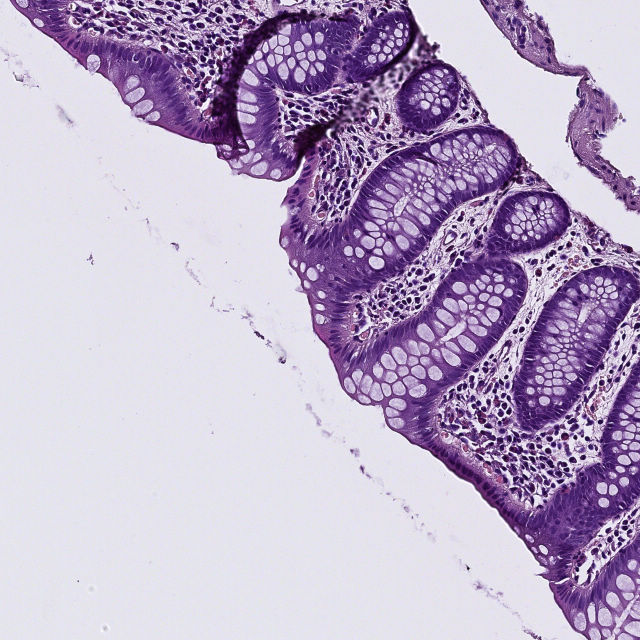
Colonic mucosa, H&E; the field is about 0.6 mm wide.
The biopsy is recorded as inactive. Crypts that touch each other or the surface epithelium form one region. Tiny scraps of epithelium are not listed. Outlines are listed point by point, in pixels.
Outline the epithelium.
(9, 0) (85, 69) (108, 80) (148, 124) (212, 145) (241, 175) (277, 183) (298, 176) (283, 199) (287, 219) (279, 240) (344, 391) (379, 407) (392, 430) (474, 487) (544, 569) (555, 603) (577, 633) (639, 639) (639, 533) (592, 583) (581, 584) (575, 575) (588, 543) (639, 499) (639, 359) (606, 419) (600, 461) (539, 506) (517, 498) (438, 426) (438, 401) (495, 347) (523, 306) (529, 281) (514, 258) (566, 233) (572, 221) (567, 202) (541, 190) (510, 196) (482, 254) (445, 278) (416, 316) (362, 341) (353, 332) (355, 297) (400, 275) (462, 205) (505, 188) (522, 162) (518, 148) (502, 130) (472, 126) (400, 150) (366, 179) (345, 219) (328, 225) (315, 219) (310, 201) (319, 136) (313, 129) (292, 141) (281, 134) (277, 88) (310, 96) (326, 91) (341, 70) (357, 82) (382, 76) (413, 49) (420, 33) (413, 15) (379, 17) (347, 56) (360, 29) (356, 16) (320, 19) (282, 11) (246, 37) (222, 94) (203, 113) (159, 52) (75, 27) (70, 4) (81, 0)
(440, 60) (429, 61) (416, 68) (395, 97) (396, 112) (410, 128) (419, 131) (434, 129) (444, 124) (456, 111) (462, 87) (461, 78) (452, 66)
(625, 268) (583, 270) (545, 304) (512, 385) (516, 419) (524, 431) (561, 420) (598, 372) (620, 324) (639, 299) (639, 281)
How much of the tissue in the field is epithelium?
About 60%.